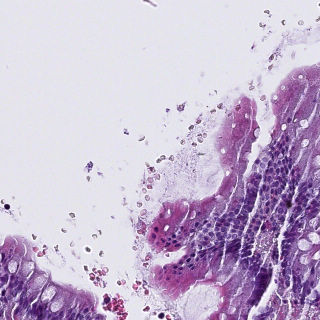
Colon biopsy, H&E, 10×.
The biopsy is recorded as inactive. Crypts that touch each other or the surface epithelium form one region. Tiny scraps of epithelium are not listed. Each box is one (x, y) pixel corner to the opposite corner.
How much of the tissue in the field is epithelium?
About 65%.
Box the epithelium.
(148, 64) to (319, 319)
(0, 238) to (106, 319)